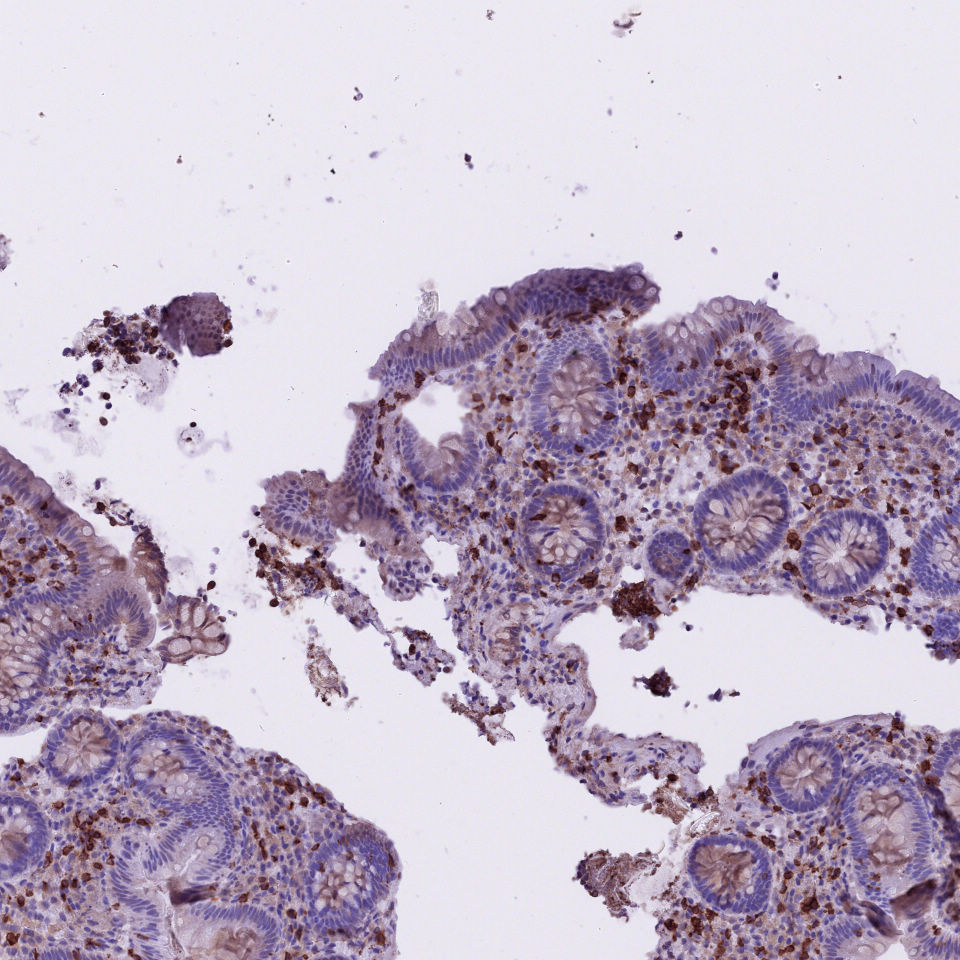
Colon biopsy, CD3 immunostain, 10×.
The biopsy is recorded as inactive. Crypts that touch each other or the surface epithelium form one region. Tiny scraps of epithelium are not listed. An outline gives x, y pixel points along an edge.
Epithelium:
(175, 299) (164, 310) (163, 338) (174, 347) (186, 347) (195, 353) (218, 350) (230, 329) (228, 307) (213, 294)
(659, 288) (637, 267) (548, 270) (501, 287) (468, 309) (403, 329) (369, 372) (379, 393) (348, 404) (354, 424) (340, 477) (332, 482) (321, 471) (301, 468) (261, 479) (266, 527) (295, 547) (325, 551) (340, 533) (365, 534) (397, 556) (420, 555) (377, 465) (392, 456) (419, 487) (455, 493) (475, 473) (479, 443) (466, 426) (432, 444) (400, 410) (434, 378) (477, 362) (530, 321) (542, 325) (548, 338) (532, 384) (530, 428) (556, 455) (595, 451) (613, 436) (618, 416) (610, 361) (591, 320) (613, 310) (644, 316) (660, 302)
(639, 332) (646, 381) (663, 397) (691, 389) (733, 339) (748, 336) (768, 357) (775, 408) (795, 423) (811, 424) (855, 399) (884, 399) (944, 432) (959, 447) (959, 400) (936, 379) (898, 371) (873, 353) (822, 353) (813, 337) (797, 331) (763, 302) (718, 296) (686, 316) (647, 324)
(0, 444) (0, 497) (34, 519) (70, 559) (58, 582) (0, 608) (0, 735) (27, 729) (46, 692) (52, 661) (67, 642) (115, 628) (124, 632) (127, 649) (139, 652) (153, 639) (157, 618) (172, 630) (159, 645) (166, 662) (185, 664) (228, 650) (229, 636) (215, 607) (167, 589) (166, 563) (148, 528) (136, 527) (130, 554) (124, 556)
(557, 484) (540, 491) (526, 506) (521, 541) (532, 571) (544, 578) (566, 579) (587, 569) (601, 555) (605, 527) (591, 495) (569, 484)
(763, 469) (723, 479) (698, 500) (693, 515) (697, 540) (720, 574) (742, 575) (758, 568) (785, 538) (791, 520) (788, 490)
(878, 517) (857, 509) (840, 510) (808, 532) (799, 563) (812, 592) (823, 598) (850, 596) (869, 587) (885, 570) (893, 542)
(959, 491) (925, 526) (905, 558) (910, 583) (928, 602) (959, 600)
(528, 602) (509, 605) (496, 619) (492, 631) (491, 659) (495, 667) (501, 670) (509, 670) (517, 661) (521, 625) (534, 611)
(677, 531) (663, 532) (652, 539) (646, 548) (649, 569) (666, 581) (682, 578) (694, 560) (693, 544)
(181, 729) (155, 724) (132, 739) (130, 784) (169, 824) (154, 838) (126, 839) (111, 861) (108, 892) (130, 919) (127, 955) (57, 946) (13, 959) (268, 959) (275, 953) (281, 929) (272, 915) (216, 897) (238, 847) (234, 791)
(74, 711) (48, 734) (42, 760) (61, 786) (92, 787) (115, 771) (123, 754) (123, 740) (103, 716)
(826, 738) (797, 739) (769, 765) (769, 787) (789, 811) (806, 813) (825, 807) (842, 778) (842, 755)
(870, 765) (846, 784) (836, 807) (860, 903) (819, 938) (821, 955) (877, 959) (899, 940) (911, 959) (959, 959) (959, 937) (930, 914) (939, 879) (926, 808) (897, 768)
(959, 730) (927, 756) (922, 769) (925, 796) (959, 846)
(0, 795) (0, 879) (13, 879) (44, 854) (50, 830) (37, 803) (21, 795)
(370, 824) (358, 824) (326, 843) (302, 875) (307, 919) (321, 937) (347, 938) (399, 879) (401, 866) (391, 841)
(698, 841) (686, 860) (686, 870) (700, 897) (728, 913) (758, 912) (773, 887) (768, 853) (758, 842) (734, 835) (712, 834)
Epithelium makes up about 40% of the tissue, in 18 regions, 7 cut by the border.